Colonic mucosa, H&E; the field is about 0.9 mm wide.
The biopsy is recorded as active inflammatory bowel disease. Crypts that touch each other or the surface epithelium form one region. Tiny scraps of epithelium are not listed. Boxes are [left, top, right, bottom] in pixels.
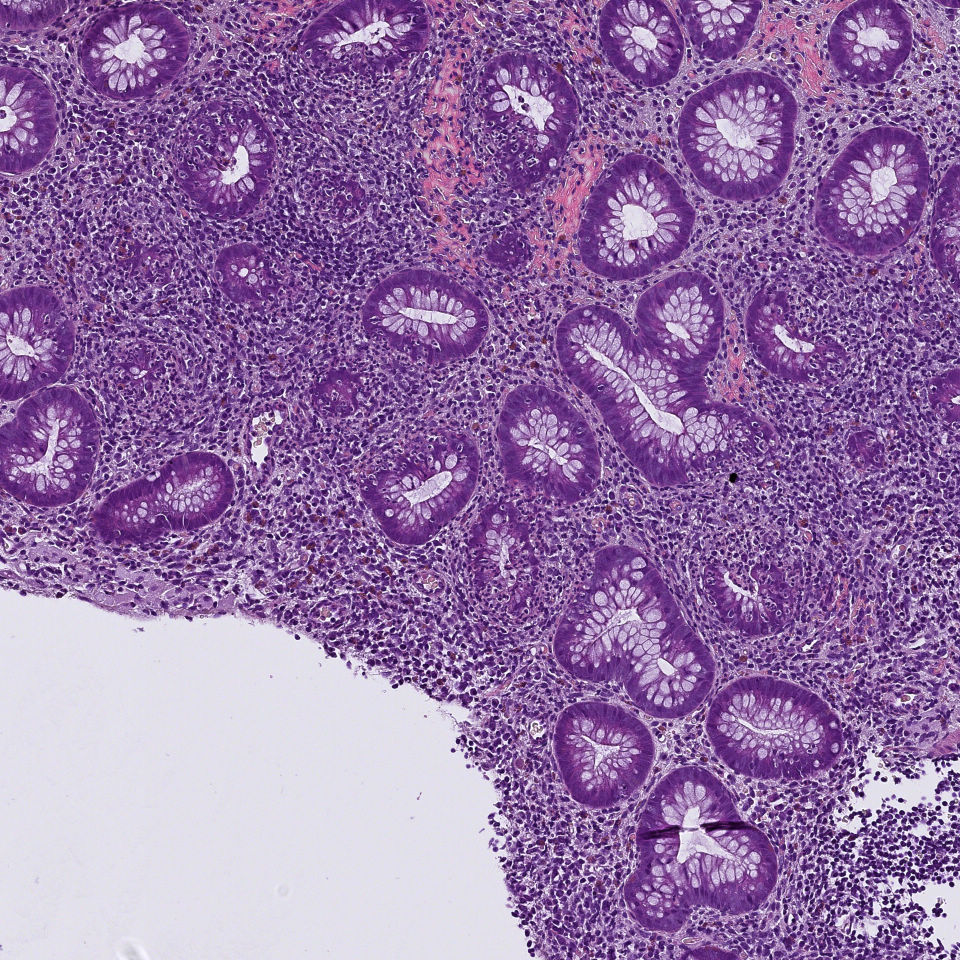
Epithelium makes up about 35% of the tissue, in 34 regions, 11 cut by the border.
Epithelium:
[0, 67, 58, 174]
[0, 0, 76, 31]
[79, 2, 190, 101]
[176, 100, 277, 219]
[300, 0, 431, 83]
[475, 52, 579, 192]
[600, 0, 685, 87]
[678, 71, 798, 202]
[678, 0, 762, 61]
[816, 127, 931, 257]
[829, 0, 913, 86]
[214, 244, 279, 303]
[486, 230, 531, 271]
[578, 155, 696, 282]
[930, 163, 959, 290]
[0, 286, 76, 401]
[120, 348, 161, 390]
[311, 368, 378, 418]
[362, 268, 490, 364]
[556, 271, 777, 487]
[746, 290, 852, 385]
[929, 369, 959, 424]
[0, 387, 100, 508]
[93, 452, 235, 545]
[359, 432, 480, 546]
[469, 504, 540, 618]
[497, 385, 601, 504]
[844, 430, 885, 471]
[554, 545, 716, 719]
[703, 531, 792, 638]
[554, 701, 656, 809]
[624, 767, 779, 933]
[706, 676, 845, 781]
[679, 946, 740, 959]